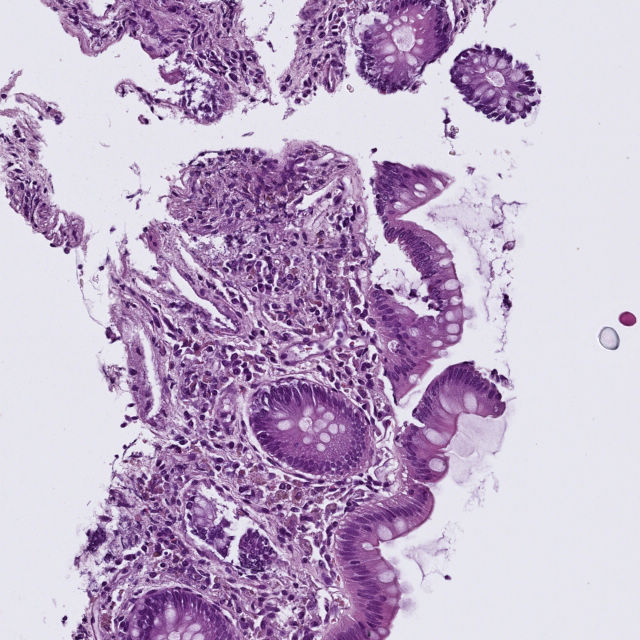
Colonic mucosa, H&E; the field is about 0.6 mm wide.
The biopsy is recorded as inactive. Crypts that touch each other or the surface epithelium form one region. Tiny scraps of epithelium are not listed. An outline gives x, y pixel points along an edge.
Epithelium makes up about 25% of the tissue, in 9 regions, 3 cut by the border.
Epithelium:
443,4 391,0 379,7 361,35 359,75 384,94 411,86 451,45 453,26
455,59 453,83 469,103 489,117 509,120 524,116 538,103 535,80 527,79 527,66 505,50 471,48
386,161 378,167 373,188 376,213 387,241 396,244 427,286 430,308 435,312 434,315 419,315 381,284 368,281 364,285 365,298 382,341 380,362 383,375 390,384 393,401 398,405 420,383 433,362 462,339 467,307 464,286 446,243 431,231 403,218 438,197 448,186 447,175 426,166 409,167
248,399 257,441 295,470 349,477 366,468 374,455 366,416 341,393 312,381 260,389
473,366 453,364 427,387 395,449 396,491 359,507 336,532 335,555 350,607 322,639 388,637 402,588 398,570 380,545 407,536 431,516 434,490 448,473 449,446 460,420 495,418 507,406 496,386
194,481 182,498 182,513 186,526 205,548 219,558 225,559 229,555 231,544 235,539 233,535 226,532 232,525 224,515 226,506 219,503 215,498 208,498 202,493 203,487 210,489 214,486 211,480
215,489 219,496 225,501 232,502 236,505 236,508 233,511 235,519 237,520 242,517 252,517 252,513 247,504 223,487 218,486
123,625 126,639 239,639 215,606 179,588 148,593
261,525 256,529 251,527 246,529 238,542 237,557 238,567 258,574 281,569 285,565 285,559